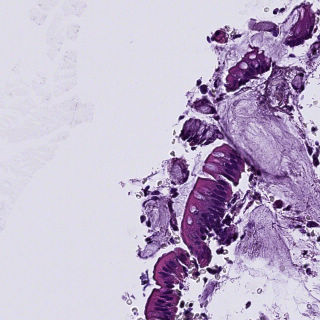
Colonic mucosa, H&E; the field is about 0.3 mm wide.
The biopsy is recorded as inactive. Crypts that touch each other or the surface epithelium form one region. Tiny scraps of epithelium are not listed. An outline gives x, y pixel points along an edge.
Epithelium:
196,117 183,121 179,133 182,140 193,149 219,139 224,142 207,157 188,197 180,224 183,246 168,253 155,267 155,287 146,304 146,319 176,319 181,286 192,269 211,262 210,243 222,238 227,203 249,162 247,153 232,137
271,60 256,48 249,51 229,71 226,87 230,92 242,88 270,68
308,4 301,5 303,15 290,29 290,34 284,41 285,45 289,47 300,46 313,35 316,28 316,17
Epithelium makes up about 25% of the tissue, in 3 regions, 1 cut by the border.